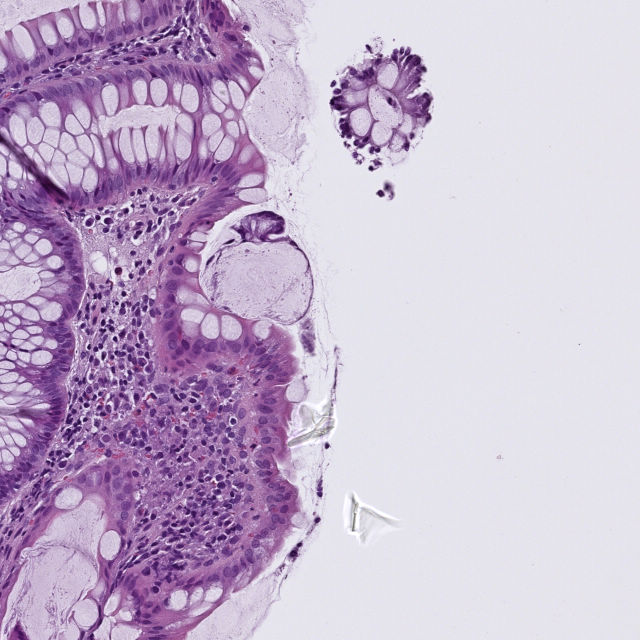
Colonic mucosa, H&E; the field is about 0.6 mm wide.
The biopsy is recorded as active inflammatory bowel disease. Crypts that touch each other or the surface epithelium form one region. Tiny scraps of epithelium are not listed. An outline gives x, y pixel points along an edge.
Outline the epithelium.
222,0 62,7 22,24 29,55 13,31 0,37 0,88 65,56 148,33 183,9 218,48 212,63 159,59 46,84 0,107 0,273 35,268 39,280 28,297 3,299 0,293 0,510 39,470 67,407 74,317 86,278 81,243 59,209 103,207 139,187 203,187 180,227 150,323 166,371 191,373 228,362 252,380 255,526 240,551 213,568 175,573 147,560 125,567 133,511 147,479 142,467 122,455 68,475 42,496 0,584 0,639 10,594 54,522 87,501 97,502 103,532 117,536 118,548 109,558 97,557 97,581 87,595 95,619 77,628 76,639 185,639 272,563 296,527 301,500 282,470 291,452 289,388 299,367 293,340 279,327 262,332 257,319 218,307 201,284 202,252 215,224 250,206 243,193 263,190 268,178 244,117 264,63; excluding 99,125 102,119 111,118 132,107 151,107 155,109 170,107 176,109 180,117 188,120 190,128 186,130 178,122 173,125 172,130 163,126 158,127 156,130 156,150 151,152 147,142 143,142 144,157 141,158 134,148 129,153 124,151 124,130 122,128 110,129 104,133 99,129; excluding 47,106 54,106 58,112 59,124 56,129 61,135 69,135 75,139 85,137 92,146 92,151 84,155 86,163 77,181 70,177 61,181 55,180 50,174 54,161 41,154 42,142 34,141 30,137 32,121 37,121 46,132 49,130 44,119 44,110
404,49 350,70 331,100 343,135 377,155 384,150 408,153 433,117 432,97 418,90 424,66
236,229 241,239 252,243 274,243 288,238 284,219 270,210 246,215
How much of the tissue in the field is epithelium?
About 50%.